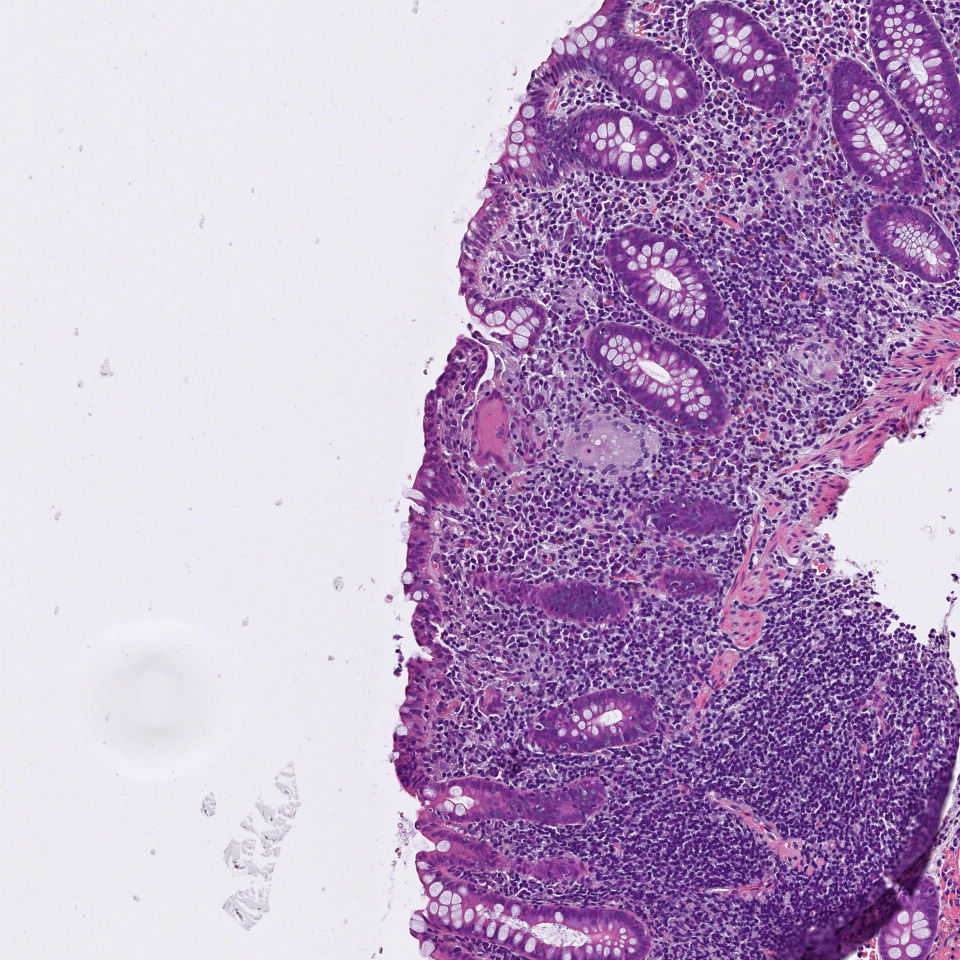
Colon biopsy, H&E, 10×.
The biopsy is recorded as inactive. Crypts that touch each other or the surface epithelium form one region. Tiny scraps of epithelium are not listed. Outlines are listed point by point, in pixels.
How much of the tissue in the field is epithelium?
About 25%.
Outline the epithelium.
(637, 0) (604, 0) (531, 74) (504, 151) (487, 170) (483, 203) (461, 242) (458, 293) (470, 314) (515, 357) (537, 345) (547, 317) (544, 308) (528, 297) (497, 300) (483, 291) (482, 264) (509, 219) (510, 187) (550, 189) (582, 170) (631, 181) (657, 181) (678, 160) (664, 133) (634, 114) (595, 107) (557, 118) (554, 98) (560, 85) (569, 77) (599, 78) (643, 108) (668, 117) (685, 115) (702, 100) (701, 82) (690, 67) (628, 30) (629, 13)
(696, 9) (688, 31) (706, 61) (753, 105) (774, 116) (788, 114) (800, 86) (782, 46) (756, 20) (728, 3) (711, 2)
(839, 62) (830, 73) (832, 124) (848, 162) (877, 189) (906, 194) (919, 191) (925, 177) (922, 162) (898, 108) (862, 65) (849, 59)
(874, 0) (870, 43) (880, 74) (927, 138) (953, 149) (959, 144) (959, 80) (939, 30) (916, 0)
(607, 243) (606, 257) (615, 275) (645, 310) (693, 336) (721, 333) (727, 323) (724, 308) (690, 249) (639, 228) (622, 230)
(868, 217) (869, 236) (890, 261) (929, 283) (945, 283) (956, 276) (955, 247) (929, 215) (913, 206) (889, 204)
(462, 338) (447, 357) (443, 373) (425, 399) (422, 425) (425, 450) (413, 486) (415, 494) (411, 500) (414, 504) (408, 509) (406, 567) (401, 579) (405, 594) (415, 603) (411, 621) (414, 638) (421, 651) (430, 657) (420, 654) (407, 664) (405, 700) (399, 709) (400, 723) (393, 734) (395, 772) (407, 793) (420, 803) (415, 828) (434, 845) (433, 849) (424, 849) (416, 856) (416, 872) (428, 901) (423, 910) (412, 913) (408, 929) (418, 941) (422, 954) (431, 959) (482, 959) (451, 944) (441, 936) (442, 933) (507, 947) (530, 959) (643, 959) (649, 951) (650, 938) (643, 925) (623, 911) (531, 905) (443, 872) (450, 867) (489, 869) (497, 860) (487, 844) (457, 833) (449, 826) (485, 820) (573, 824) (592, 815) (604, 799) (601, 785) (589, 781) (577, 782) (553, 793) (522, 793) (472, 777) (441, 782) (428, 773) (418, 757) (426, 742) (427, 688) (450, 661) (447, 650) (438, 641) (441, 608) (431, 575) (434, 517) (440, 505) (453, 505) (461, 498) (458, 482) (443, 459) (440, 401) (454, 387) (472, 348) (478, 347) (482, 357) (481, 366) (470, 384) (472, 388) (479, 383) (488, 358) (483, 346); excluding (532, 929) (539, 924) (550, 923) (558, 929) (565, 928) (573, 930) (580, 935) (585, 935) (588, 937) (588, 940) (579, 946) (572, 944) (561, 944) (557, 946) (553, 943) (546, 943)
(590, 334) (588, 354) (634, 400) (693, 435) (722, 430) (727, 399) (698, 358) (639, 327) (608, 323)
(645, 508) (646, 517) (663, 533) (697, 536) (723, 534) (733, 530) (738, 521) (735, 511) (700, 497) (675, 495) (662, 498)
(472, 580) (473, 585) (490, 590) (507, 604) (533, 605) (562, 620) (600, 624) (618, 618) (626, 611) (617, 592) (587, 581) (536, 587) (492, 574) (476, 576)
(661, 582) (664, 590) (678, 600) (710, 595) (720, 585) (712, 575) (698, 571) (669, 571)
(490, 687) (478, 700) (479, 711) (483, 715) (501, 715) (505, 712) (505, 705) (501, 700) (503, 695) (496, 688)
(656, 707) (652, 699) (632, 691) (598, 691) (559, 706) (542, 718) (533, 739) (545, 747) (576, 753) (629, 744) (654, 730)
(529, 869) (533, 875) (544, 881) (565, 880) (573, 877) (577, 872) (574, 866) (564, 861) (545, 861)
(927, 853) (903, 859) (896, 875) (900, 893) (872, 923) (882, 959) (926, 959) (935, 942) (940, 898)